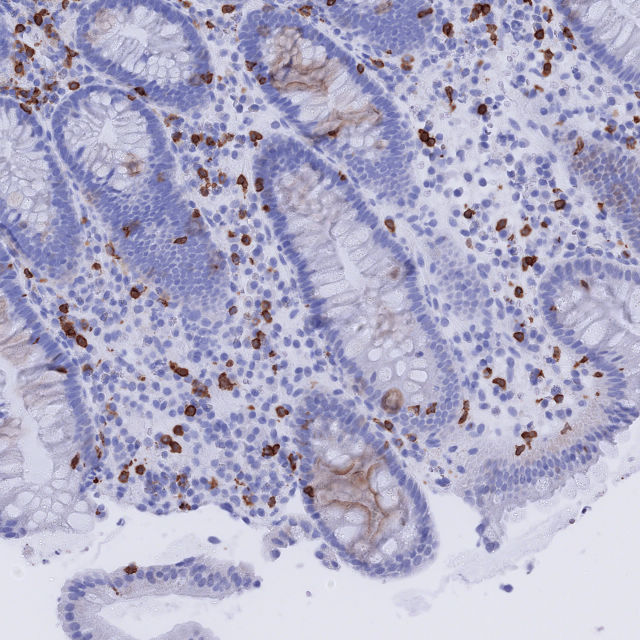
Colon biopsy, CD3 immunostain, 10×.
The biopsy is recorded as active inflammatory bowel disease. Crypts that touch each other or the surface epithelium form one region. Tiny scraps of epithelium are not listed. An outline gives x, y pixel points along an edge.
Epithelium makes up about 50% of the tissue, in 14 regions, 9 cut by the border.
Epithelium:
(0, 97) (0, 355) (16, 370) (15, 391) (25, 410) (57, 408) (54, 421) (38, 436) (50, 457) (50, 477) (39, 488) (22, 483) (4, 489) (4, 483) (25, 476) (22, 469) (5, 470) (22, 464) (25, 454) (22, 420) (11, 412) (0, 369) (0, 535) (19, 540) (73, 532) (71, 515) (104, 519) (107, 512) (90, 497) (102, 478) (104, 459) (77, 366) (30, 304) (0, 239) (4, 236) (32, 269) (64, 282) (79, 267) (84, 226) (37, 114)
(0, 15) (0, 67) (4, 67) (8, 64) (16, 44) (16, 40) (6, 22)
(72, 94) (52, 119) (55, 143) (114, 252) (190, 322) (221, 321) (232, 300) (227, 263) (177, 182) (162, 118) (110, 86)
(80, 13) (76, 45) (96, 69) (160, 107) (190, 112) (211, 103) (212, 58) (189, 17) (160, 0) (100, 0)
(252, 11) (239, 49) (265, 97) (379, 199) (411, 211) (422, 189) (412, 132) (392, 98) (312, 24) (267, 5)
(315, 0) (336, 24) (355, 30) (392, 55) (419, 50) (433, 28) (434, 11) (428, 0)
(550, 0) (585, 52) (639, 95) (639, 0)
(266, 137) (253, 158) (254, 184) (294, 267) (310, 329) (402, 427) (419, 437) (452, 435) (468, 421) (464, 387) (414, 259) (336, 168) (291, 138)
(432, 236) (425, 244) (428, 269) (447, 306) (467, 321) (489, 321) (495, 300) (468, 255) (451, 235)
(571, 140) (563, 149) (569, 174) (608, 212) (639, 258) (639, 157) (619, 147)
(639, 269) (582, 257) (557, 264) (540, 283) (544, 324) (590, 373) (595, 398) (582, 419) (529, 452) (496, 449) (478, 468) (463, 499) (479, 515) (475, 532) (489, 554) (501, 549) (514, 512) (586, 477) (639, 418)
(311, 391) (294, 416) (301, 496) (310, 518) (291, 517) (267, 539) (269, 556) (278, 558) (303, 538) (321, 540) (314, 553) (331, 571) (346, 563) (372, 578) (400, 578) (432, 564) (439, 535) (418, 482) (360, 412) (325, 391)
(262, 583) (244, 565) (221, 563) (204, 556) (188, 557) (173, 564) (130, 565) (112, 572) (96, 570) (79, 574) (67, 583) (58, 615) (70, 639) (132, 639) (107, 624) (100, 612) (121, 600) (144, 595) (223, 599) (259, 589)
(216, 639) (208, 630) (196, 623) (185, 624) (154, 639)